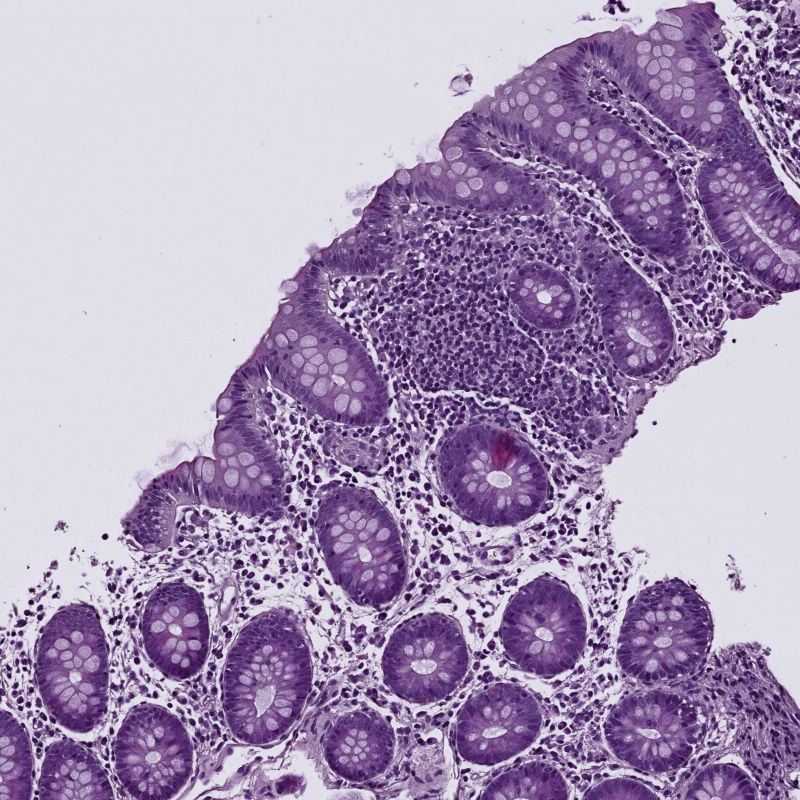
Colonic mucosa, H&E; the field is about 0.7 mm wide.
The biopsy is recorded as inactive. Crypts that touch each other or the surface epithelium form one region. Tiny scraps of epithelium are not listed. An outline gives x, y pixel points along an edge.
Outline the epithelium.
(715, 4) (691, 2) (670, 9) (643, 34) (621, 27) (549, 52) (465, 112) (439, 144) (439, 160) (401, 168) (382, 184) (361, 221) (326, 247) (313, 249) (290, 280) (291, 289) (266, 334) (216, 401) (212, 454) (157, 476) (123, 522) (126, 533) (146, 550) (160, 550) (170, 543) (183, 506) (254, 517) (281, 504) (285, 472) (257, 422) (257, 396) (263, 389) (278, 388) (323, 418) (352, 427) (378, 423) (386, 415) (387, 385) (364, 347) (334, 318) (331, 284) (335, 278) (394, 267) (400, 252) (398, 223) (411, 204) (434, 202) (484, 215) (510, 209) (535, 214) (546, 206) (540, 184) (490, 153) (491, 139) (532, 147) (586, 175) (637, 244) (663, 260) (683, 260) (690, 244) (677, 178) (643, 137) (587, 98) (595, 69) (606, 70) (672, 131) (708, 155) (697, 177) (699, 199) (730, 259) (779, 292) (799, 290) (799, 204) (776, 174) (709, 45) (723, 23)
(585, 235) (578, 242) (579, 256) (591, 277) (610, 355) (632, 377) (657, 371) (669, 359) (676, 340) (663, 301) (602, 238)
(511, 277) (509, 295) (529, 322) (555, 331) (567, 327) (573, 321) (577, 295) (563, 275) (547, 266) (532, 263) (522, 267)
(335, 489) (322, 503) (316, 520) (325, 563) (333, 580) (361, 606) (375, 607) (400, 594) (409, 575) (397, 524) (372, 491)
(468, 426) (440, 449) (443, 486) (472, 522) (500, 528) (529, 519) (547, 493) (547, 475) (538, 459) (505, 431)
(80, 603) (59, 611) (44, 628) (35, 678) (59, 723) (83, 734) (98, 725) (108, 709) (110, 650) (96, 611)
(176, 580) (153, 593) (146, 604) (140, 628) (146, 652) (166, 676) (181, 680) (195, 675) (203, 667) (209, 653) (211, 632) (202, 595)
(286, 609) (255, 617) (226, 659) (222, 701) (236, 737) (254, 746) (278, 739) (296, 722) (313, 684) (309, 648)
(444, 615) (412, 621) (391, 637) (384, 651) (385, 681) (406, 701) (421, 705) (438, 701) (457, 687) (470, 659) (463, 632)
(540, 577) (523, 586) (511, 600) (499, 635) (505, 651) (522, 670) (552, 677) (572, 668) (580, 659) (588, 627) (578, 598) (566, 587)
(678, 579) (644, 589) (628, 609) (620, 629) (619, 665) (647, 684) (692, 671) (705, 656) (714, 633) (707, 604)
(0, 710) (0, 799) (30, 799) (35, 763) (30, 738) (10, 713)
(49, 750) (39, 781) (40, 799) (114, 799) (105, 772) (91, 754) (71, 742) (56, 743)
(136, 707) (114, 742) (116, 773) (136, 799) (171, 799) (193, 770) (194, 751) (189, 735) (165, 708) (155, 704)
(354, 712) (343, 716) (329, 731) (324, 756) (338, 775) (363, 782) (383, 773) (391, 764) (395, 737) (381, 718)
(517, 685) (499, 684) (463, 707) (454, 738) (465, 760) (494, 765) (520, 754) (536, 740) (542, 723) (540, 709)
(568, 786) (556, 768) (534, 762) (495, 780) (480, 799) (568, 799)
(651, 691) (631, 696) (614, 708) (604, 732) (618, 758) (641, 771) (659, 775) (680, 768) (689, 759) (699, 739) (697, 712) (678, 696)
(684, 799) (758, 799) (752, 781) (741, 769) (719, 763) (711, 765) (696, 777)
(584, 798) (658, 799) (657, 796) (644, 785) (624, 778) (607, 780) (594, 788)
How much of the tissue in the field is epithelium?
About 45%.